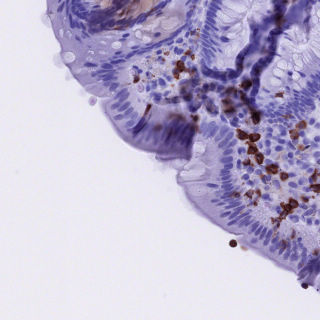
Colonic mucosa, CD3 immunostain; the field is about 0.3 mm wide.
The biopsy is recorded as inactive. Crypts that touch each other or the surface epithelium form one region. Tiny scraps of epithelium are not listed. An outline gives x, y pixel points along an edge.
Epithelium:
45,0 61,63 99,103 116,135 172,167 192,208 232,235 240,248 319,294 319,239 268,214 238,175 234,130 147,101 132,79 140,59 174,43 190,27 201,0
211,0 199,35 198,61 206,76 236,78 276,22 267,53 252,70 250,111 277,125 319,107 319,0 299,0 282,20 290,0
Epithelium makes up about 70% of the tissue, in 2 regions, 2 cut by the border.